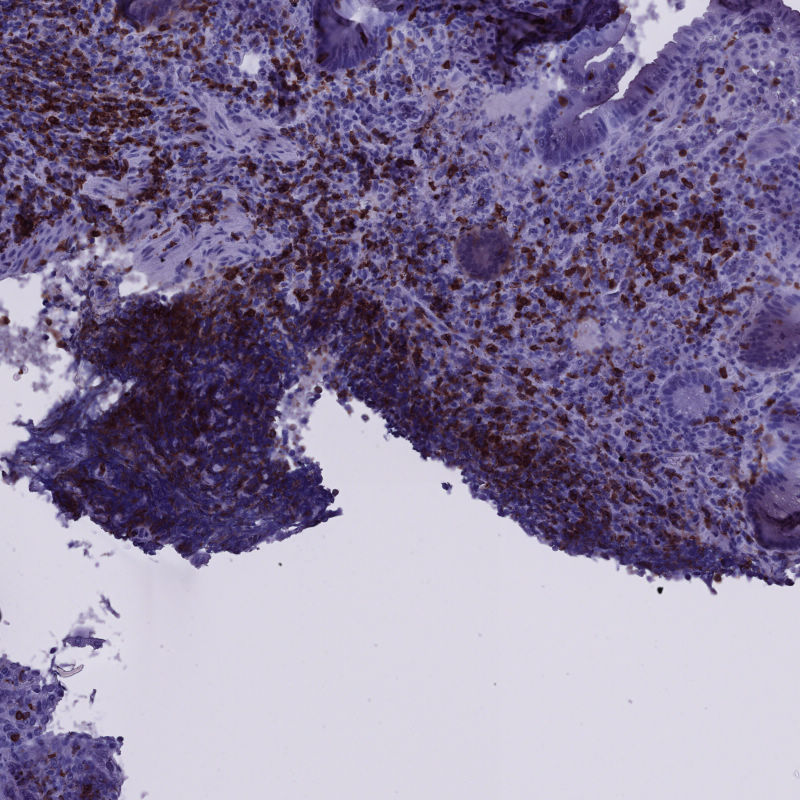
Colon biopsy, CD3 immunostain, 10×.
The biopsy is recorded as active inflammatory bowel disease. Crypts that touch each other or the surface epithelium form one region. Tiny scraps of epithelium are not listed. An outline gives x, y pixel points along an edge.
Epithelium:
(117, 9) (127, 24) (152, 27) (191, 0) (119, 0)
(316, 62) (329, 72) (343, 72) (380, 55) (418, 0) (315, 0)
(799, 12) (782, 0) (711, 0) (700, 17) (680, 27) (656, 58) (640, 69) (622, 94) (621, 81) (637, 63) (636, 54) (623, 43) (635, 25) (631, 8) (626, 7) (614, 20) (580, 33) (561, 55) (559, 72) (565, 87) (538, 115) (533, 131) (538, 158) (547, 166) (560, 166) (621, 133) (655, 101) (708, 36) (754, 10) (766, 11) (786, 34) (796, 58) (799, 83)
(799, 88) (797, 116) (782, 125) (771, 126) (755, 133) (746, 146) (745, 153) (748, 159) (753, 162) (764, 162) (799, 142)
(499, 228) (491, 227) (460, 237) (456, 255) (465, 275) (477, 280) (490, 280) (498, 277) (507, 267) (511, 258) (511, 243)
(661, 393) (663, 412) (673, 422) (685, 427) (703, 426) (726, 418) (738, 407) (732, 390) (715, 375) (705, 371) (685, 371) (675, 375)
(799, 276) (758, 312) (740, 346) (740, 360) (747, 368) (779, 370) (799, 358)
(799, 385) (771, 413) (772, 458) (745, 496) (758, 543) (771, 552) (799, 550)
Epithelium makes up about 10% of the tissue, in 8 regions, 6 cut by the border.